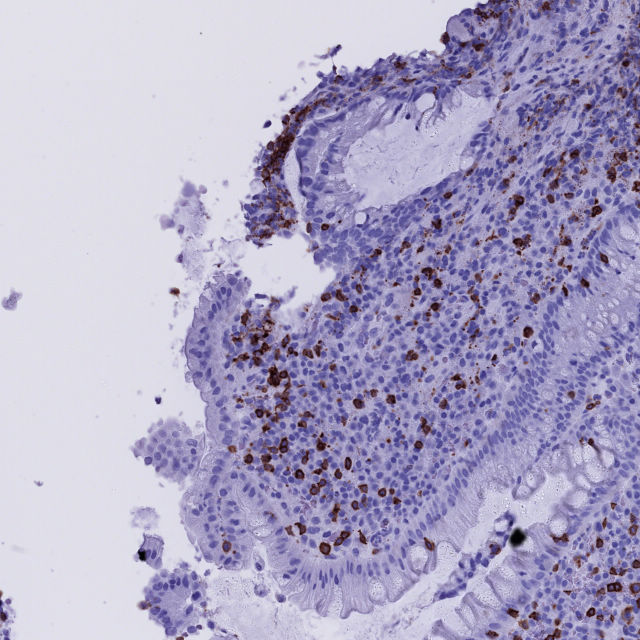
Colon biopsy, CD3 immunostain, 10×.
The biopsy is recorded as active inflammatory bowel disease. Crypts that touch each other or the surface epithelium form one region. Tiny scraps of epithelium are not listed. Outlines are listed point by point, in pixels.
Epithelium:
504,76 382,85 310,124 294,160 314,263 343,267 394,244 477,171 499,130; excluding 469,123 471,129 465,134 465,140 448,146 448,164 441,181 409,193 395,203 380,203 370,198 369,187 383,176 379,168 368,164 369,146 378,135 402,125 406,131 419,135 442,133 447,136 457,128 455,119
639,199 605,219 580,269 539,313 532,351 499,417 388,550 314,556 255,479 235,468 241,422 220,343 250,292 238,271 219,270 205,285 181,347 203,404 201,431 170,417 135,442 134,456 182,492 180,517 203,560 232,574 266,566 281,603 322,619 369,616 401,601 446,560 451,569 433,601 456,604 422,639 500,639 639,467 639,416 585,410 603,368 639,334
150,533 135,552 137,560 155,572 144,589 142,608 168,638 176,639 188,632 208,607 209,582 189,566 165,567 166,544 159,535
Epithelium makes up about 40% of the tissue, in 3 regions, 2 cut by the border.